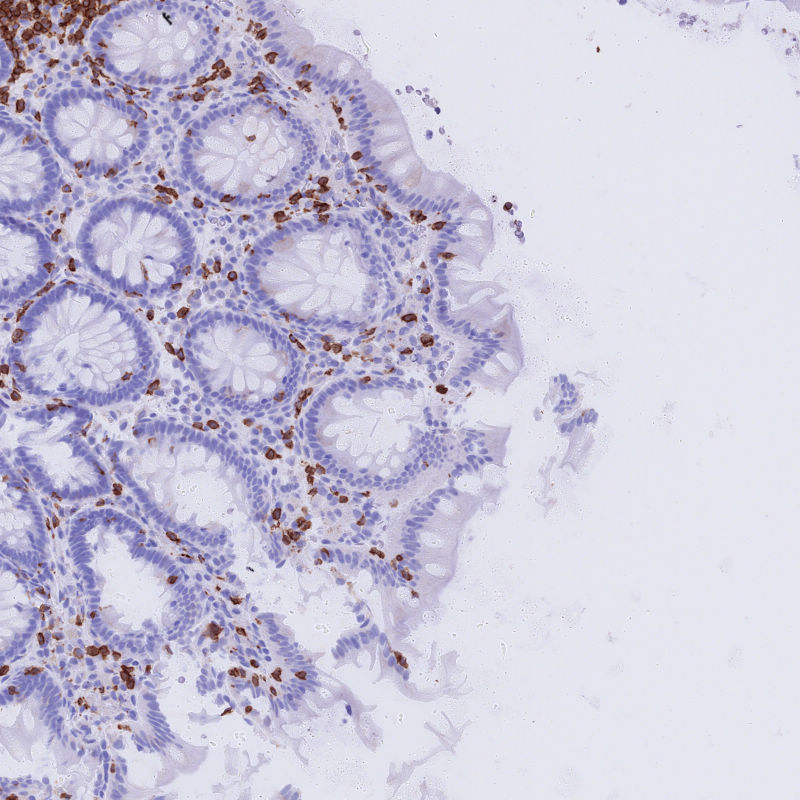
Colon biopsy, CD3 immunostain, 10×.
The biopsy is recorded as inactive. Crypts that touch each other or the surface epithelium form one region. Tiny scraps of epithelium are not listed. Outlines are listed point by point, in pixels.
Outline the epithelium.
143,109 105,89 66,88 44,106 48,142 23,123 0,117 0,240 29,238 23,257 32,267 12,267 0,254 6,272 0,276 0,304 29,296 53,273 55,253 46,236 14,216 44,211 57,199 62,179 56,156 83,178 116,175 150,143 152,124
0,36 0,86 9,77 12,66 8,43
90,34 95,63 138,87 190,82 207,69 220,42 215,18 184,0 129,3 99,20
231,0 247,17 266,62 340,118 350,157 389,200 427,225 433,316 458,343 459,354 436,396 413,379 345,377 320,391 304,415 305,443 321,474 395,505 410,501 393,523 388,553 333,545 295,554 271,516 271,472 234,445 173,418 138,420 128,439 110,443 108,457 146,519 169,537 222,553 226,578 242,589 244,583 230,569 237,559 232,526 217,520 199,525 195,512 185,520 176,516 172,484 178,456 204,451 203,463 188,461 183,476 205,471 216,457 215,480 227,485 230,503 246,516 239,526 249,533 248,560 265,569 270,562 277,569 289,563 299,576 316,570 330,584 345,587 343,605 357,625 335,641 333,667 352,663 360,668 357,658 366,651 372,666 378,662 377,679 390,679 413,699 417,688 409,680 408,658 421,652 407,638 426,617 440,618 439,598 457,576 466,525 478,510 498,504 504,488 483,479 484,467 506,469 511,432 480,420 479,428 466,426 465,419 452,425 448,410 465,412 474,383 506,392 525,367 516,307 496,299 506,288 495,279 456,276 469,272 465,265 482,270 496,243 495,216 454,176 427,167 391,92 356,56 316,43 290,0; excluding 362,570 366,570 371,575 371,588 380,593 384,619 383,630 381,630 374,621 374,616 367,600 362,599 357,595 354,590 354,585 350,581 351,577 356,577; excluding 418,408 416,414 403,415 397,419 399,423 403,421 408,422 409,436 405,449 399,451 394,444 388,449 388,453 381,463 378,463 377,459 383,453 382,449 368,452 367,444 365,444 357,455 353,455 350,452 351,444 349,443 344,449 339,449 336,446 340,437 339,433 325,433 329,425 353,418 352,415 338,410 337,408 341,405 341,402 337,402 337,398 345,401 351,400 352,405 357,409 368,411 370,408 364,402 365,398 369,397 383,401 385,399 383,393 392,390 408,399 412,403 410,405 412,407
318,124 265,95 214,105 183,132 177,150 180,174 196,190 232,208 250,210 285,201 309,178 320,158
95,205 78,232 76,247 87,268 108,286 129,296 154,299 179,289 190,278 197,263 197,243 187,222 172,209 133,195
254,243 243,262 248,289 286,322 351,334 375,321 391,290 376,241 350,214 292,219; excluding 348,259 355,266 358,272 364,275 365,282 359,295 353,295 348,305 339,307 332,299 332,295 340,289 334,283 319,283 317,281 317,276 320,273 328,273 333,277 336,274 340,274 344,261
74,281 38,299 6,349 16,382 47,403 16,414 34,425 18,434 12,462 0,448 0,518 29,520 9,530 0,525 0,579 13,577 10,587 0,584 0,612 16,611 0,620 0,628 10,631 0,635 0,670 35,636 52,578 48,524 25,478 58,501 105,494 110,477 86,442 90,410 138,400 159,367 149,326 124,304; excluding 33,445 45,444 53,446 60,443 66,444 70,449 69,458 74,460 73,468 75,473 70,473 65,478 63,478 61,480 61,484 58,485 58,476 49,473 48,465 43,459 42,455 37,452 31,452
187,330 182,348 204,397 244,417 276,410 297,391 303,370 300,353 270,320 213,309; excluding 259,344 267,345 268,350 265,352 265,355 274,361 273,366 269,369 254,368 247,364 247,360 251,356 252,351
559,373 549,380 543,403 547,405 549,401 553,406 551,411 556,415 553,421 558,433 568,440 560,466 578,472 590,455 595,441 587,428 596,426 599,414 592,407 581,406 583,396 579,385 571,381 566,374
119,512 93,509 79,515 70,527 69,553 92,635 110,650 146,662 141,721 128,734 138,752 157,754 162,768 152,787 132,783 127,760 119,753 127,746 123,733 110,733 101,741 78,736 67,725 61,688 49,673 33,666 0,689 1,711 20,706 12,725 0,722 0,745 17,761 19,749 30,760 31,746 43,740 55,757 57,773 67,778 52,784 47,775 40,779 29,773 12,778 0,775 0,799 6,799 4,793 23,790 73,798 79,791 86,793 90,783 92,799 175,799 175,791 165,793 161,787 181,773 195,772 207,756 207,745 189,743 171,729 158,701 170,688 161,686 169,677 162,673 168,664 160,657 184,653 196,661 197,650 205,643 199,636 203,597 177,561 137,522; excluding 107,535 114,535 127,546 132,559 148,566 163,588 161,595 169,595 159,620 148,617 138,629 133,629 132,624 119,621 123,616 111,604 102,604 106,579 94,563 98,552 109,547
196,666 200,672 194,683 200,696 211,693 212,702 224,708 214,715 204,708 199,713 191,712 188,717 192,722 204,725 236,712 256,732 267,735 276,748 289,744 306,766 308,759 300,753 305,737 290,736 288,726 300,726 305,721 310,724 336,706 341,706 345,717 352,720 356,733 369,732 373,738 378,737 368,713 375,708 363,704 347,685 316,665 323,654 304,648 295,639 294,631 283,622 284,614 260,611 255,604 250,607 273,653 270,675 248,668 221,670 209,658
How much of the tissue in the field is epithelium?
About 65%.